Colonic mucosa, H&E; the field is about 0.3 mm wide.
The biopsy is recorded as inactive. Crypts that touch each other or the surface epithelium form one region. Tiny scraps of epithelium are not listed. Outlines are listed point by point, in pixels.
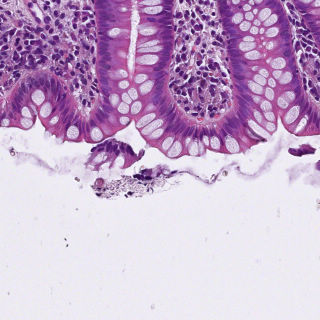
Epithelium makes up about 55% of the tissue, in 2 regions, 2 cut by the border.
Epithelium:
0,95 0,128 26,131 38,120 61,141 90,144 83,165 97,173 104,164 111,170 118,157 124,170 144,156 116,137 131,123 148,146 172,160 208,151 244,153 272,136 279,123 297,137 319,136 319,105 303,88 279,0 215,0 233,106 218,121 188,118 169,93 176,0 92,0 99,97 90,111 46,72 26,77 9,97
291,0 319,49 319,0